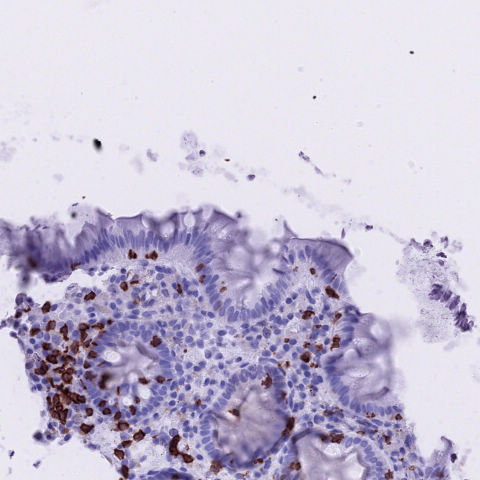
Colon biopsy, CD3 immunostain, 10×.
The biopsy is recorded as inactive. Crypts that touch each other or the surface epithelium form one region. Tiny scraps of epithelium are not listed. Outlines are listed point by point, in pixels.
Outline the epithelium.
0,225 0,254 50,275 140,257 182,263 197,275 213,310 229,323 266,316 308,274 341,305 338,332 324,364 332,395 365,417 398,418 403,413 395,392 393,330 351,303 346,272 354,256 335,239 258,242 240,213 229,215 211,205 166,216 100,214 72,231 49,223 21,229
121,321 101,331 93,341 83,389 86,397 115,422 136,423 165,402 173,380 173,359 154,325
277,367 257,363 235,372 199,423 202,448 217,467 251,468 286,440 289,399
279,479 392,479 385,459 367,440 313,428 294,436
444,436 441,437 444,448 442,450 435,449 428,458 423,473 425,479 449,479 446,465 447,456 453,443
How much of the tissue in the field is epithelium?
About 45%.